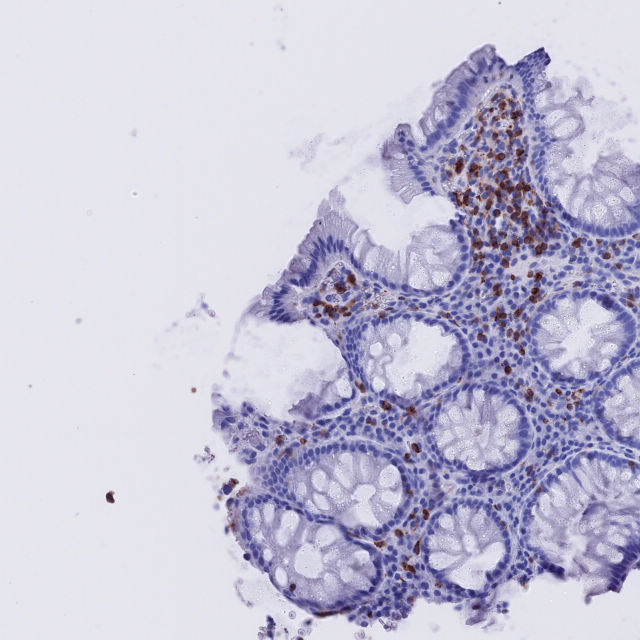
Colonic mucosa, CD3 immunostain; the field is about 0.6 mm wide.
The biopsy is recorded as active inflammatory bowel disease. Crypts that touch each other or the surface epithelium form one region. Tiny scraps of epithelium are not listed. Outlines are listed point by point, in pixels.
Epithelium makes up about 55% of the tissue, in 8 regions, 3 cut by the border.
Epithelium:
380,149 388,188 402,203 438,196 425,155 458,129 491,86 512,81 522,94 532,141 530,165 547,203 571,226 594,236 622,237 639,229 639,163 611,153 601,154 589,171 567,167 577,157 574,144 587,129 580,109 591,100 579,85 571,96 564,95 560,81 548,77 551,57 543,48 513,64 495,48 476,48 433,93 416,125 421,135 408,122 400,123
247,312 259,321 277,325 301,322 302,291 338,261 397,292 419,297 441,295 460,281 467,268 469,245 465,232 454,220 431,223 412,235 403,252 377,244 367,230 341,211 339,203 324,201 287,268 275,283 262,291
291,409 313,420 362,392 402,408 435,399 422,425 424,441 442,464 472,481 509,471 531,445 526,411 508,391 488,382 452,388 469,367 470,343 445,321 421,313 379,312 344,326 335,342 340,365; excluding 437,327 442,336 453,341 447,360 432,374 417,373 411,387 397,393 387,366 395,359 395,347 389,343 389,339 396,334 400,338 400,346 405,347 414,323
554,294 528,323 529,352 559,384 582,386 610,371 593,412 607,436 639,451 639,359 617,368 635,340 634,319 591,289; excluding 593,301 608,313 608,320 600,327 600,332 593,336 593,343 583,355 568,359 558,366 555,365 554,361 560,359 567,352 566,347 562,345 570,334 566,325 567,321 573,320 579,323 582,307 586,302
215,390 210,395 212,402 210,412 211,425 223,438 228,438 231,435 235,422 240,418 248,416 255,406 251,401 241,401 236,404
368,442 266,456 250,468 232,518 247,558 284,598 320,616 376,591 385,556 364,540 385,536 414,495 399,459; excluding 308,545 310,546 311,551 318,553 321,564 320,570 313,576 304,574 297,568 298,556 304,549 307,548; excluding 363,486 372,487 374,490 367,498 366,503 370,508 373,517 377,521 376,524 366,523 358,518 356,507 361,502 355,493
458,499 430,519 419,543 422,561 440,588 459,598 489,598 512,559 512,539 492,506 480,499; excluding 499,545 498,547 501,550 501,554 493,567 488,569 476,567 470,571 471,577 476,581 476,584 474,586 469,587 463,586 455,580 457,573 466,565 470,559 474,559 483,555 494,544
597,451 550,473 526,502 520,527 540,568 560,581 587,582 587,599 618,592 639,558 639,465